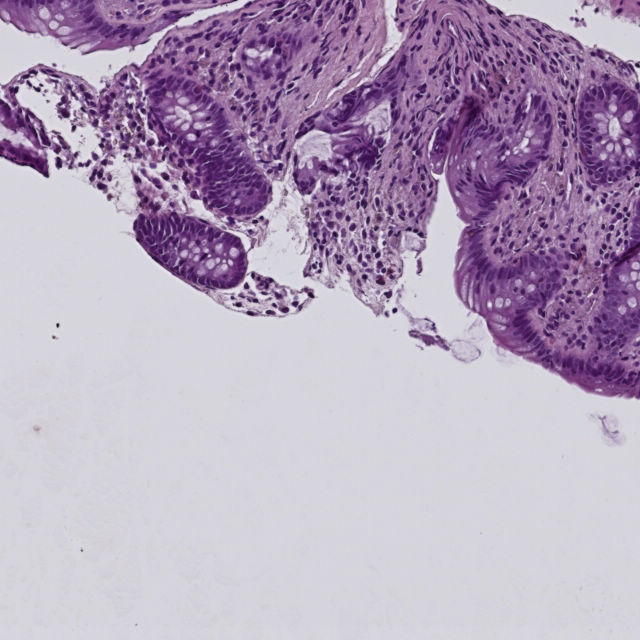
Colonic mucosa, H&E; the field is about 0.6 mm wide.
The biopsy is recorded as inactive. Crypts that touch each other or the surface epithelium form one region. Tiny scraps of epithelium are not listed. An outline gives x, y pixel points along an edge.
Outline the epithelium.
0,94 0,125 14,134 22,134 33,146 28,149 22,145 13,145 5,139 0,141 0,158 23,167 30,167 44,175 47,174 47,160 37,152 42,145 34,125 29,119 13,110
0,0 0,19 89,54 144,45 184,16 181,10 171,10 148,23 118,22 103,12 101,0
154,69 147,78 149,122 195,165 204,202 227,217 260,213 272,187 224,104 193,79
247,84 252,88 284,79 311,54 320,34 289,25 255,25 238,53
400,61 390,61 375,78 300,123 297,139 316,131 330,147 326,159 316,155 294,158 292,177 301,193 308,193 326,178 371,167 382,150 403,136 407,127 406,73
462,95 435,136 431,169 446,174 464,225 453,274 460,300 513,354 586,391 639,399 639,369 628,360 639,334 639,198 628,243 592,314 589,346 583,352 569,351 547,339 538,321 538,310 561,288 563,258 528,251 500,262 488,244 505,192 524,185 550,153 556,126 553,110 537,87 521,94 516,107 499,120 475,95
603,76 582,90 577,122 582,166 592,182 609,188 639,170 639,101 623,82
135,221 138,243 181,280 214,291 232,289 243,281 248,257 235,235 176,211 147,212
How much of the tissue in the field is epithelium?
About 40%.